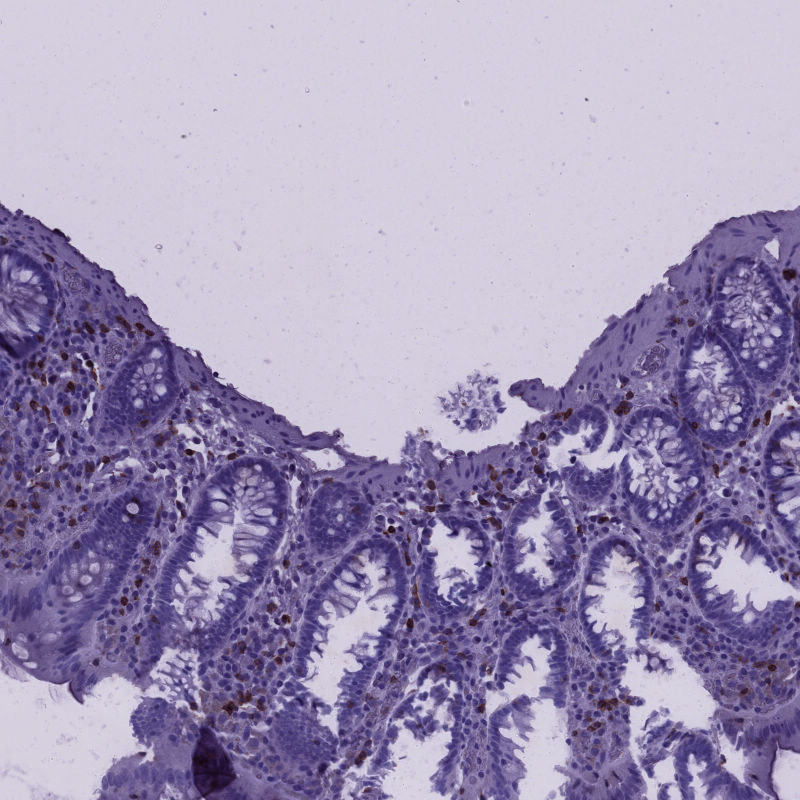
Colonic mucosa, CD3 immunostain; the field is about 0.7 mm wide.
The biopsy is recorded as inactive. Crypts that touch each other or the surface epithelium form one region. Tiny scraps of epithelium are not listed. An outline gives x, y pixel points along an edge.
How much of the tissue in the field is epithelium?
About 45%.
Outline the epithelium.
0,246 0,399 11,375 9,361 27,356 43,343 57,301 46,268 32,256
756,254 738,255 719,272 709,323 687,339 674,384 681,416 658,407 635,411 607,448 624,450 616,471 594,471 577,461 562,470 573,499 603,503 617,471 630,505 649,530 673,531 694,512 706,487 699,442 726,448 747,434 756,401 752,382 767,387 781,376 793,318 799,353 799,299 792,311 771,268
173,344 146,341 105,386 93,415 99,444 113,446 145,433 174,405 180,386
287,482 267,459 246,456 199,492 161,570 132,672 107,663 92,643 98,615 153,522 156,498 142,489 111,500 43,575 22,579 0,565 2,656 21,673 64,686 77,701 102,681 159,688 151,674 169,652 185,664 214,656 273,564 289,510; excluding 230,527 232,529 230,554 233,561 233,572 231,574 219,574 214,577 202,575 196,570 195,565 205,554 206,541 209,538 218,539 222,530
354,485 333,481 314,496 303,523 309,543 319,555 343,550 367,528 367,498
543,485 518,502 503,541 505,574 513,590 529,600 544,599 565,588 577,561 577,535 568,507 556,492 545,500; excluding 547,514 548,515 548,523 540,533 540,536 543,540 543,545 540,547 534,538 530,535 525,534 522,531 522,529 530,521 536,521 543,514
586,403 573,413 561,427 561,430 564,433 574,435 579,432 583,425 588,425 591,432 585,439 585,446 590,452 593,452 601,445 606,434 607,420 606,413 601,407 593,403
779,425 768,439 762,471 770,510 785,538 799,548 799,419
383,538 358,542 307,603 292,676 277,695 276,716 267,732 271,747 295,769 311,770 335,755 337,738 323,723 331,715 331,705 307,688 311,666 324,656 333,623 352,614 362,602 383,604 384,623 375,632 365,631 345,651 353,663 343,670 335,702 337,727 344,736 358,722 372,676 391,647 408,581 398,550
560,631 529,622 516,629 505,641 494,679 497,689 502,691 522,678 524,667 535,666 534,658 524,650 525,645 531,641 546,653 547,671 535,696 522,694 492,714 489,721 487,779 483,785 474,790 456,781 465,673 458,661 441,658 422,669 416,689 404,698 390,717 376,755 367,769 367,775 362,777 361,798 390,797 384,790 382,781 397,766 394,746 401,733 407,732 420,743 437,735 447,738 444,744 445,754 430,778 431,787 437,794 443,796 450,791 450,799 519,799 520,784 526,775 526,766 521,755 524,743 534,731 534,705 550,701 558,711 562,711 567,704 568,645
454,515 443,516 440,520 449,531 447,538 462,537 469,544 469,554 473,560 471,572 452,567 441,575 437,573 438,552 430,547 432,528 436,522 433,517 420,535 421,600 428,613 445,621 466,616 491,580 491,549 487,535 477,523
610,537 592,549 584,570 578,604 583,632 595,654 615,666 645,655 645,670 661,668 669,674 673,668 666,663 670,659 649,652 644,645 653,617 654,588 648,562 626,536; excluding 614,561 620,564 617,574 628,580 629,595 634,602 628,620 635,633 633,645 629,644 621,631 609,627 595,615 604,599 603,592 608,588 606,575
715,520 696,532 689,552 687,574 694,598 705,616 733,639 749,645 769,644 784,635 793,604 778,599 758,607 748,597 741,601 733,590 719,588 713,574 729,548 737,550 748,565 759,561 772,570 774,561 750,527 735,519
98,796 299,799 236,767 213,733 199,726 189,713 162,697 145,696 131,716 132,728 145,750 116,762 103,777
649,799 646,781 627,748 624,758 610,769 602,783 588,784 577,778 565,791 565,799
669,720 667,720 661,726 655,726 642,736 634,738 634,741 637,743 638,748 642,753 637,755 637,757 639,758 641,766 647,772 649,777 652,777 653,774 652,765 659,760 664,759 665,754 668,753 662,747 661,742 670,732 673,723
799,693 792,702 769,716 752,718 730,709 719,716 718,724 726,740 745,758 744,782 726,768 722,757 706,738 696,733 684,738 673,754 678,799 766,799 767,795 775,796 773,770 779,754 791,752 799,755